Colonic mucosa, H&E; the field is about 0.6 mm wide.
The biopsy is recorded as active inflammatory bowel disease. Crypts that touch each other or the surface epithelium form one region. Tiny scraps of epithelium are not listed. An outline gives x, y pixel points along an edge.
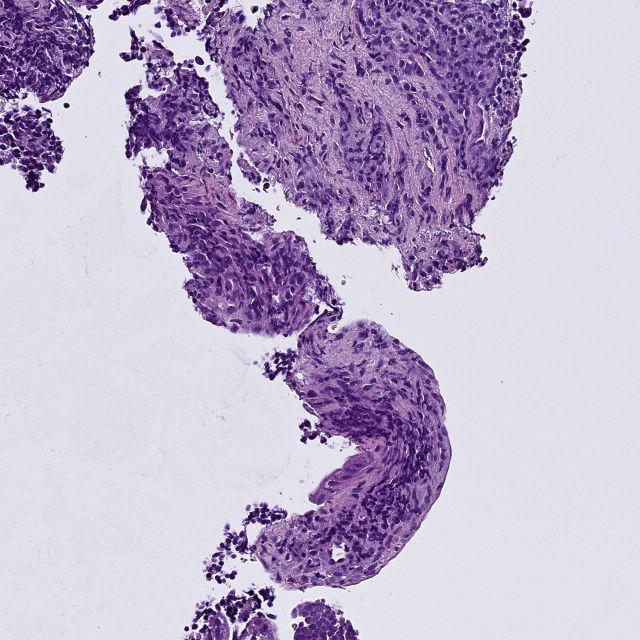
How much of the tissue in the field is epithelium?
Under 5%.
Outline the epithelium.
371,449 361,446 357,454 349,457 341,468 331,473 309,494 309,500 314,504 322,504 342,487 360,479 376,465 377,461
202,639 277,639 276,629 262,612 254,614 243,629 231,630 220,609 207,617
291,613 293,617 303,619 294,626 294,639 358,639 342,612 335,611 322,599 301,604